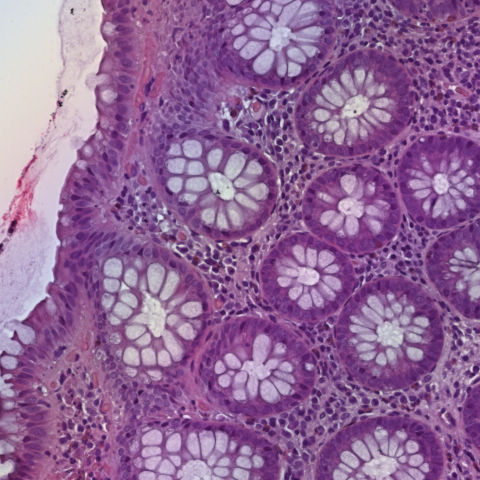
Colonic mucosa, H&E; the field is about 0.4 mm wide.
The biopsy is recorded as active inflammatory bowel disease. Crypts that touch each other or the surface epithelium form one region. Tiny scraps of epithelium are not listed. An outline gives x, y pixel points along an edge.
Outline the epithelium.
101,0 96,125 61,191 53,280 13,333 16,349 0,354 0,462 9,467 0,479 52,479 52,388 82,328 94,333 113,479 279,479 279,452 262,436 185,417 190,389 218,409 266,417 308,398 319,359 260,317 226,322 199,355 213,323 201,275 113,219 147,55 141,0
335,0 174,0 157,95 142,122 139,155 164,202 189,228 218,241 255,233 271,216 279,191 275,168 256,148 227,135 221,116 238,89 288,89 319,68 337,35
393,56 363,49 328,68 295,109 303,143 344,158 390,144 406,128 413,105 408,73
389,0 400,12 428,21 457,20 479,10 479,0
380,172 337,167 308,187 302,214 310,232 285,237 260,267 264,295 281,315 314,322 334,313 357,280 344,252 373,251 396,235 399,200
466,137 428,136 415,142 400,160 397,180 411,217 426,227 447,229 479,213 479,145
479,221 440,237 426,258 427,275 434,287 461,314 479,320
401,277 367,284 334,329 339,361 352,378 375,390 412,385 435,368 444,351 444,327 434,302
444,450 435,432 420,420 400,415 367,418 347,426 324,446 315,479 441,479
478,385 470,393 465,402 461,414 461,420 462,421 462,428 466,433 467,438 473,446 479,451 479,385
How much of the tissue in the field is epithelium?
About 65%.